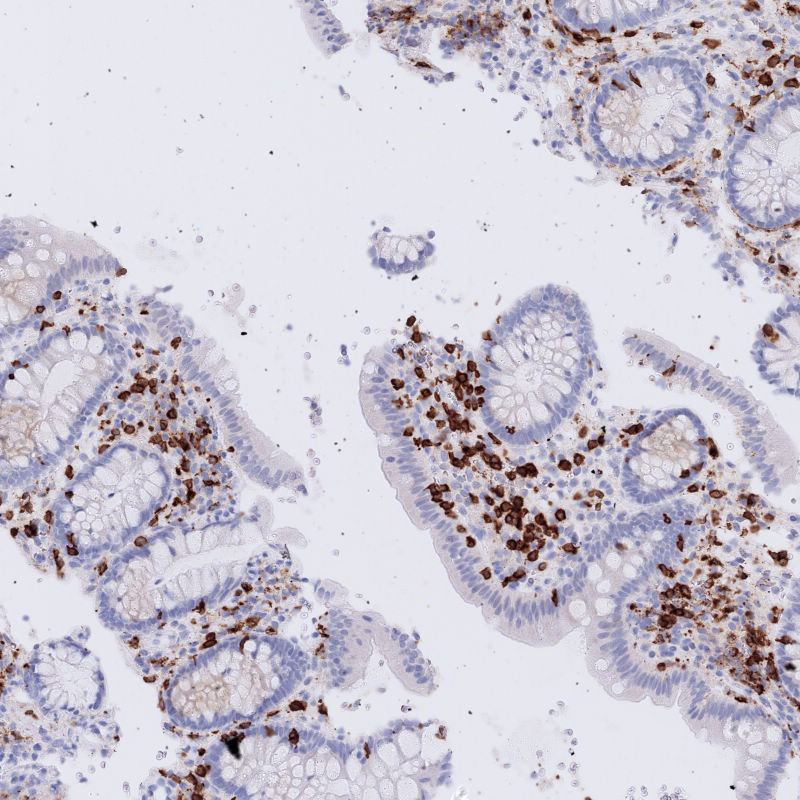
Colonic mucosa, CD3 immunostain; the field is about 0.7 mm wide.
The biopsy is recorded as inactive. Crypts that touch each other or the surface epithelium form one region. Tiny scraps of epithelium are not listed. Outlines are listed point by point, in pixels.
Epithelium makes up about 55% of the tissue, in 17 regions, 10 cut by the border.
Epithelium:
(296, 0) (307, 27) (327, 56) (339, 52) (353, 40) (328, 7) (330, 4) (335, 5) (337, 0) (331, 0) (329, 5) (325, 0)
(550, 0) (563, 21) (590, 37) (658, 23) (691, 0)
(695, 63) (670, 53) (647, 54) (601, 83) (587, 120) (598, 155) (622, 167) (661, 167) (689, 155) (711, 117) (706, 78); excluding (669, 95) (672, 100) (672, 105) (670, 106) (669, 111) (659, 116) (658, 120) (655, 119) (652, 124) (652, 128) (647, 130) (640, 123) (640, 120) (645, 114) (646, 107) (643, 103) (656, 95)
(799, 90) (774, 99) (752, 117) (725, 160) (724, 191) (730, 203) (766, 229) (799, 221) (799, 163) (785, 170) (775, 160) (780, 143) (799, 133) (790, 115) (792, 109) (799, 113)
(0, 346) (35, 328) (72, 284) (98, 277) (119, 279) (126, 276) (127, 268) (92, 238) (73, 232) (63, 234) (42, 218) (4, 217) (0, 220)
(369, 238) (371, 244) (368, 256) (372, 267) (383, 270) (391, 277) (423, 270) (436, 250) (431, 241) (435, 237) (432, 232) (403, 236) (394, 235) (390, 228) (383, 227)
(669, 198) (661, 207) (663, 212) (681, 214) (683, 221) (691, 223) (698, 230) (707, 234) (709, 239) (714, 243) (714, 247) (718, 246) (720, 248) (717, 258) (711, 265) (712, 267) (720, 271) (721, 277) (725, 282) (735, 285) (741, 284) (744, 278) (736, 255) (723, 238) (721, 229) (709, 213) (687, 198) (681, 196)
(123, 336) (97, 324) (65, 326) (0, 376) (1, 487) (38, 479) (73, 449) (128, 366); excluding (98, 338) (101, 340) (101, 348) (91, 356) (95, 361) (95, 367) (87, 372) (96, 377) (90, 386) (90, 392) (88, 394) (77, 392) (70, 395) (65, 402) (57, 399) (51, 404) (53, 407) (64, 409) (67, 413) (65, 424) (67, 434) (62, 437) (56, 432) (53, 435) (56, 446) (51, 448) (36, 435) (42, 425) (39, 417) (41, 406) (27, 395) (10, 396) (6, 385) (9, 381) (19, 380) (16, 375) (18, 370) (24, 370) (33, 377) (36, 363) (44, 363) (52, 369) (58, 363) (72, 359) (75, 351) (70, 345) (70, 339) (73, 335) (81, 333) (87, 341)
(129, 294) (123, 305) (121, 326) (151, 347) (171, 354) (175, 369) (216, 415) (226, 451) (236, 467) (249, 480) (272, 492) (285, 487) (295, 497) (308, 496) (303, 469) (291, 456) (279, 451) (238, 405) (239, 382) (235, 372) (231, 371) (226, 377) (220, 372) (229, 361) (223, 354) (215, 362) (208, 360) (209, 352) (216, 346) (215, 340) (205, 334) (195, 335) (195, 323) (189, 316) (181, 315) (180, 303) (170, 304) (157, 297) (172, 287) (157, 287) (150, 294)
(371, 349) (360, 370) (358, 401) (377, 439) (380, 469) (410, 521) (429, 530) (460, 597) (480, 607) (487, 622) (495, 620) (502, 635) (529, 646) (552, 646) (582, 629) (587, 662) (610, 696) (631, 702) (647, 696) (666, 708) (676, 702) (695, 734) (704, 730) (709, 743) (738, 752) (732, 788) (737, 799) (777, 799) (795, 757) (787, 726) (758, 704) (720, 695) (695, 669) (652, 666) (637, 653) (624, 620) (628, 603) (654, 580) (669, 576) (701, 539) (703, 510) (686, 493) (717, 452) (701, 417) (675, 407) (647, 423) (626, 451) (620, 473) (625, 497) (641, 510) (594, 534) (561, 586) (544, 594) (515, 593) (495, 581) (474, 538) (436, 493) (398, 386) (397, 346)
(557, 284) (526, 295) (481, 336) (479, 416) (510, 448) (539, 444) (571, 420) (600, 365) (587, 306); excluding (531, 363) (535, 367) (535, 370) (541, 373) (542, 383) (538, 389) (525, 393) (515, 382) (512, 384) (506, 384) (503, 382) (503, 377) (508, 376) (515, 378) (514, 374) (517, 369) (523, 364)
(625, 333) (622, 341) (625, 353) (640, 368) (650, 366) (661, 388) (679, 385) (711, 402) (716, 401) (733, 415) (743, 455) (758, 475) (766, 495) (779, 495) (786, 486) (798, 482) (799, 458) (794, 445) (764, 404) (745, 388) (742, 379) (724, 375) (717, 366) (705, 363) (653, 332)
(788, 295) (758, 327) (751, 356) (760, 378) (775, 387) (774, 394) (799, 400) (799, 294)
(45, 515) (53, 541) (70, 559) (89, 561) (106, 554) (118, 555) (94, 588) (95, 611) (105, 628) (146, 636) (170, 622) (223, 605) (242, 582) (246, 568) (236, 560) (212, 566) (208, 570) (209, 588) (203, 567) (198, 567) (195, 575) (188, 569) (168, 580) (171, 589) (163, 574) (179, 560) (217, 547) (245, 544) (242, 531) (246, 524) (255, 527) (265, 544) (299, 545) (303, 541) (294, 527) (270, 529) (272, 507) (262, 498) (247, 512) (231, 518) (166, 525) (125, 551) (168, 505) (173, 492) (173, 475) (163, 455) (130, 441) (100, 450) (62, 488)
(44, 640) (32, 648) (22, 667) (22, 688) (42, 716) (80, 729) (106, 704) (100, 659) (71, 635); excluding (56, 659) (77, 669) (85, 669) (92, 672) (91, 677) (97, 686) (97, 690) (90, 704) (87, 706) (82, 704) (70, 705) (68, 693) (63, 689) (61, 684) (62, 678) (55, 665)
(165, 684) (165, 709) (185, 731) (250, 726) (224, 735) (203, 763) (212, 786) (227, 799) (363, 799) (367, 788) (375, 789) (378, 799) (399, 799) (403, 778) (416, 783) (414, 799) (431, 799) (438, 787) (452, 784) (451, 750) (427, 763) (419, 752) (408, 757) (400, 750) (393, 766) (378, 754) (382, 746) (396, 745) (403, 731) (421, 739) (434, 724) (431, 719) (393, 719) (355, 741) (293, 719) (254, 725) (278, 711) (311, 672) (324, 677) (327, 691) (350, 691) (365, 679) (374, 650) (407, 691) (429, 696) (438, 688) (437, 671) (418, 648) (417, 636) (388, 624) (379, 612) (354, 609) (337, 581) (309, 581) (326, 608) (311, 655) (285, 637) (246, 633) (194, 654)
(799, 577) (792, 583) (791, 590) (786, 597) (786, 606) (782, 612) (780, 626) (775, 639) (774, 672) (776, 679) (798, 702)